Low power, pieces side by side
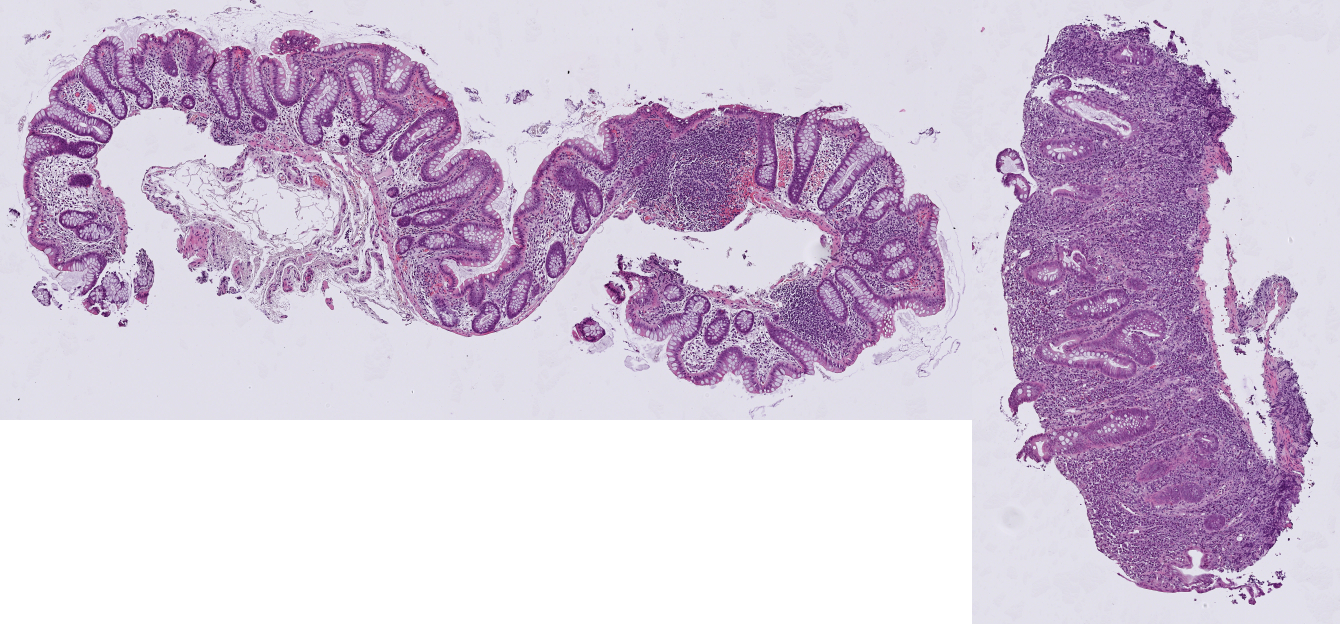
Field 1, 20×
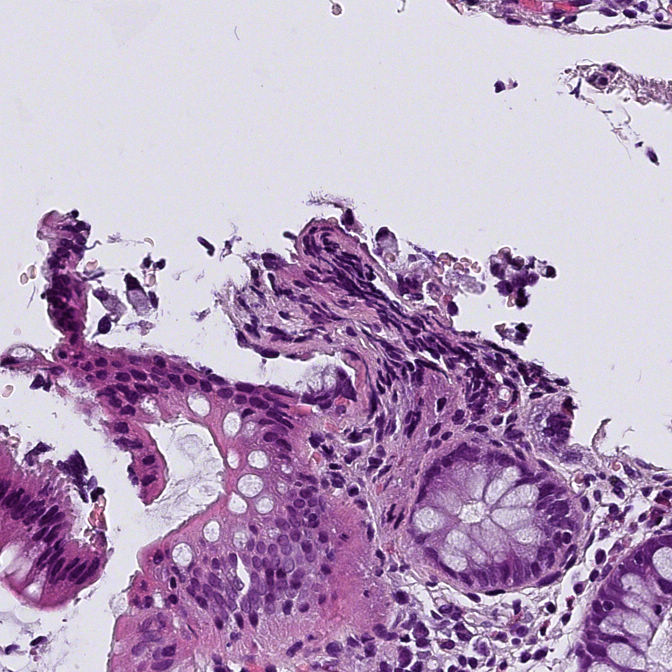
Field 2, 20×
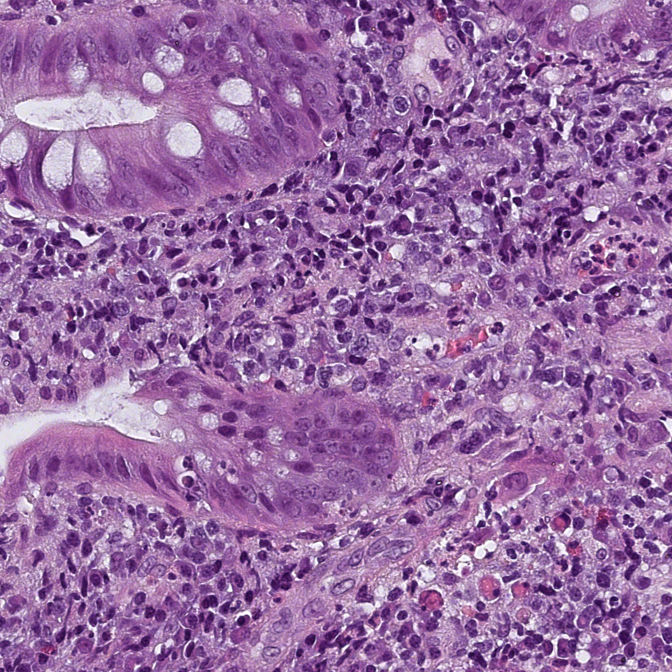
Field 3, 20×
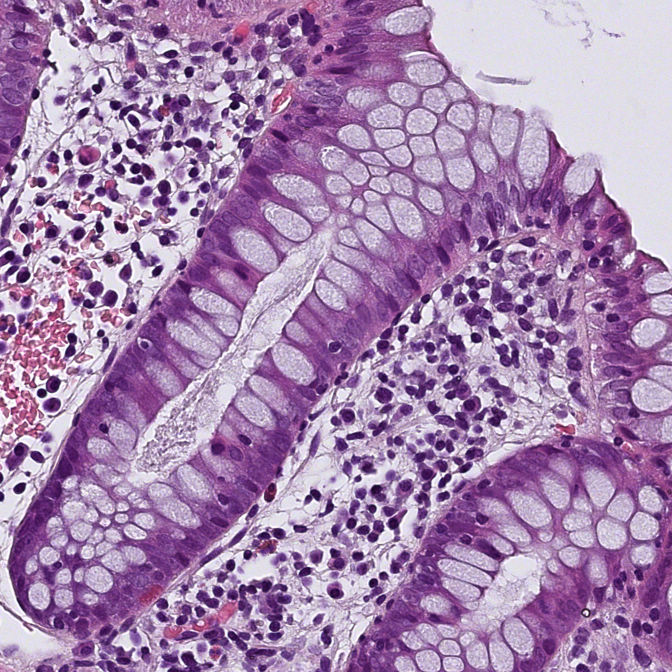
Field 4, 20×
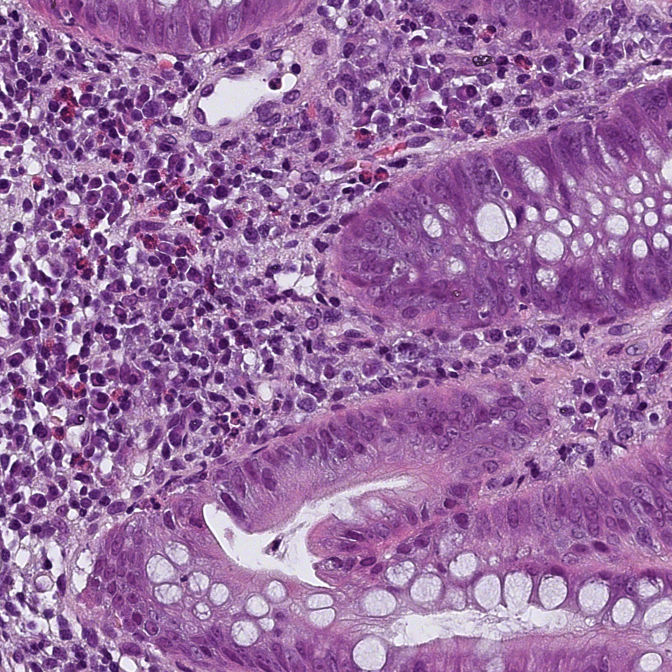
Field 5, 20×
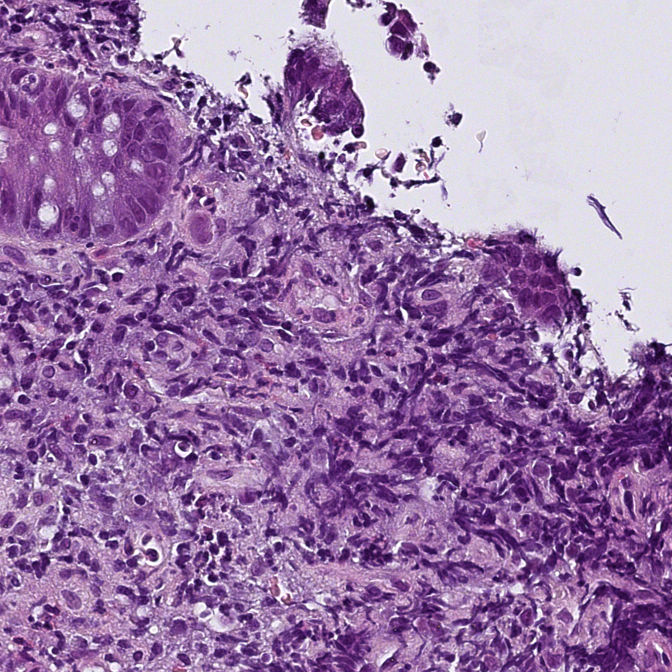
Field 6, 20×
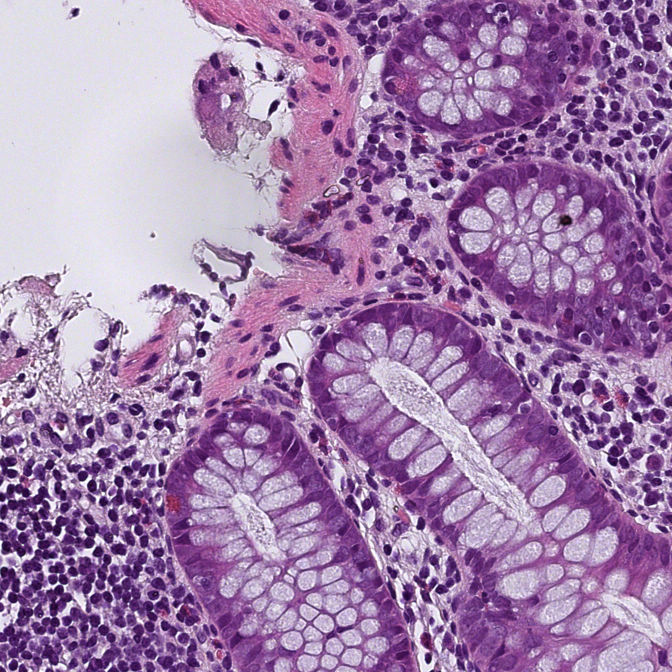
Endoscopic colon biopsy, H&E.
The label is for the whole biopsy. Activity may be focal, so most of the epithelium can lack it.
Active colitis: neutrophils are present within the epithelium.